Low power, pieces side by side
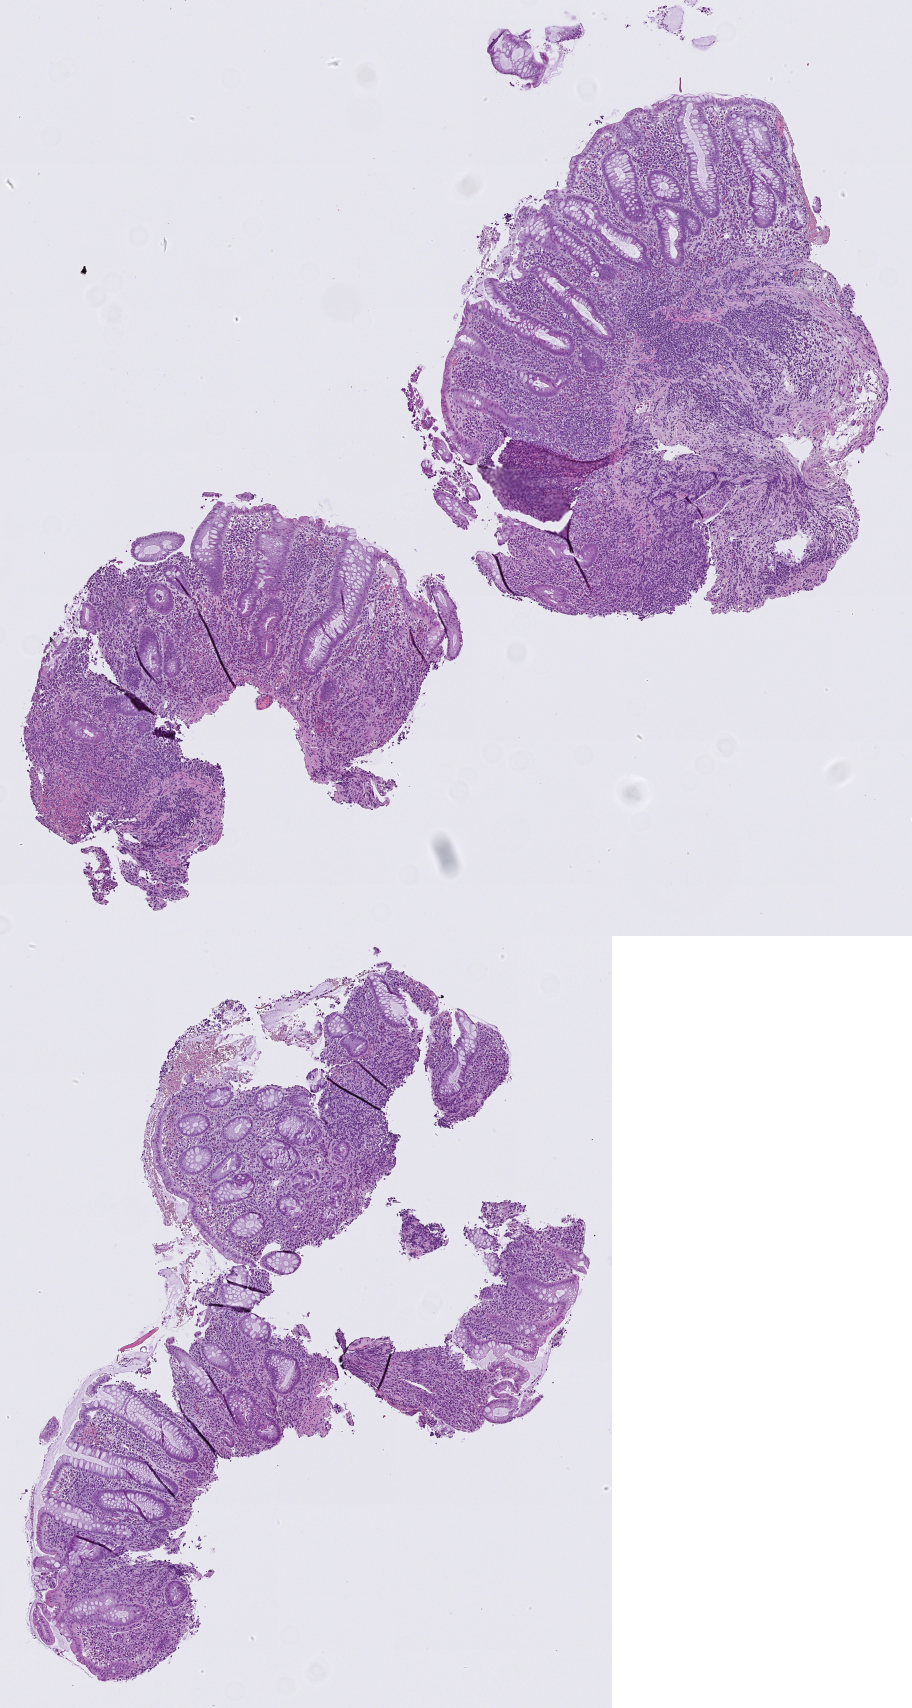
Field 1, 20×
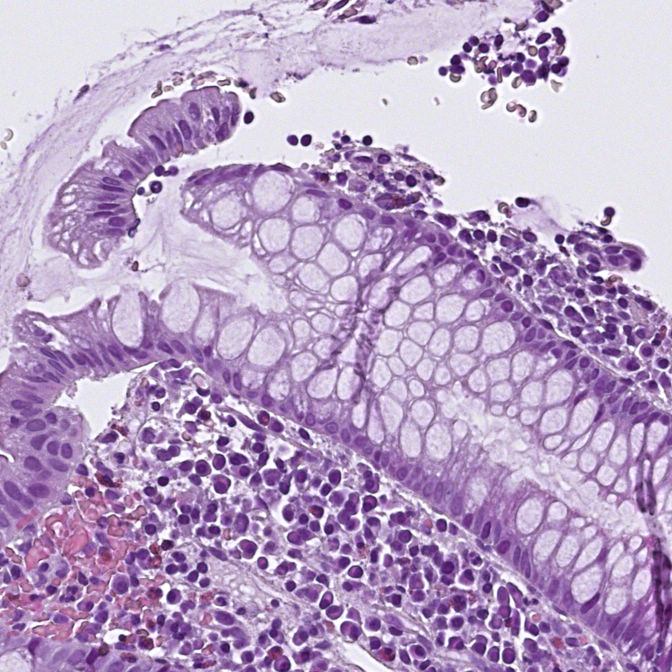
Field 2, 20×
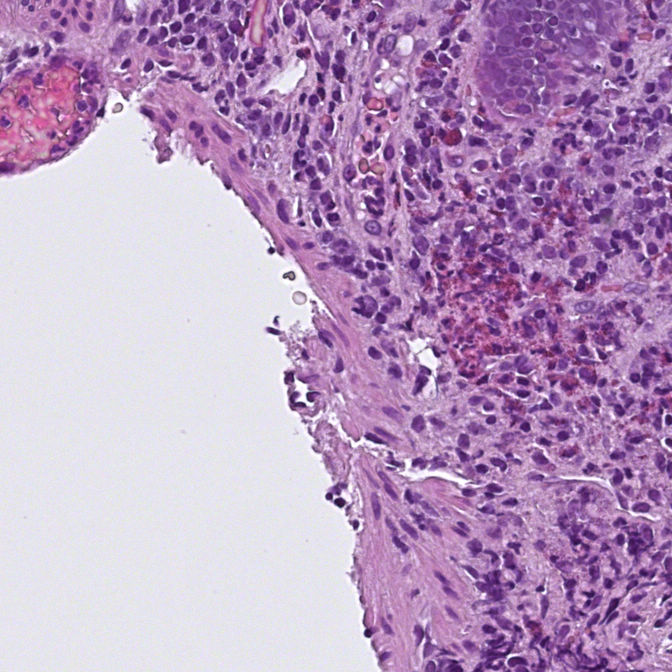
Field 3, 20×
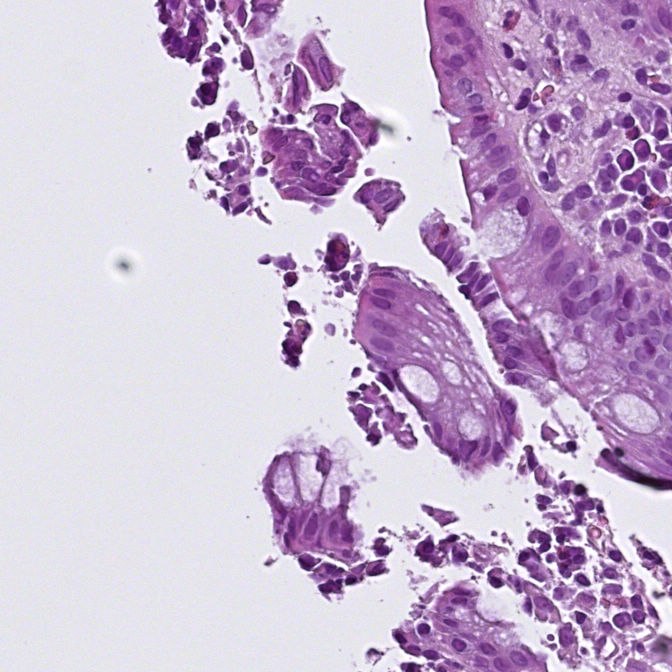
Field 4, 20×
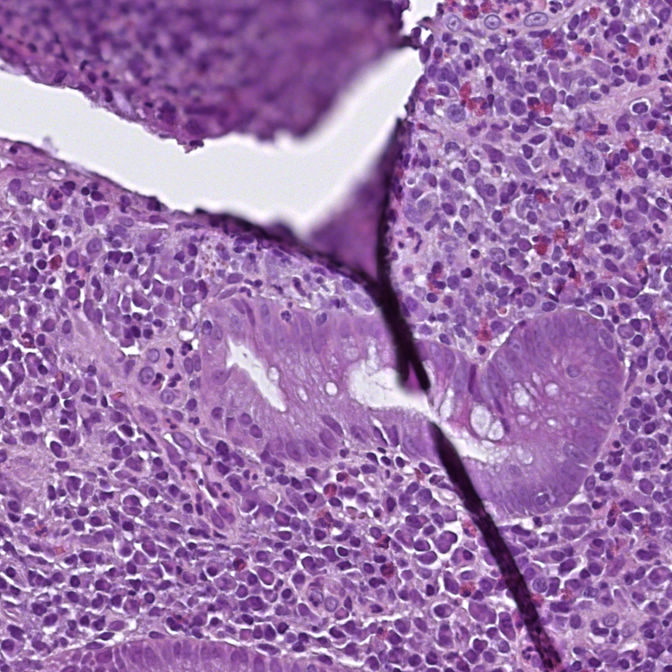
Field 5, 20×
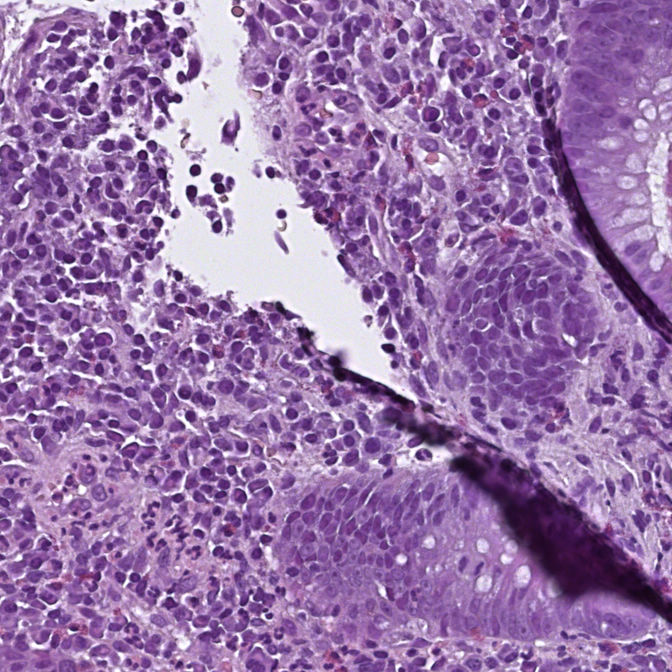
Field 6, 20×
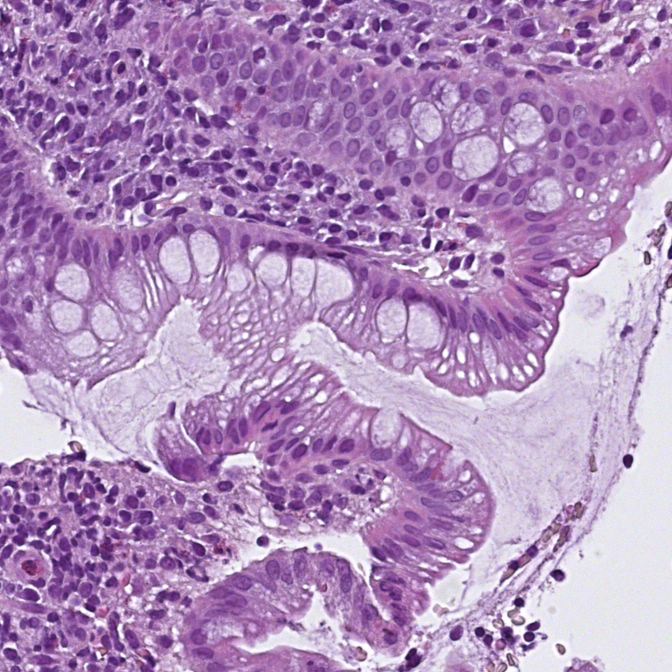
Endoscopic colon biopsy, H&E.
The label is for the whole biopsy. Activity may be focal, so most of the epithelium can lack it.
Active colitis: neutrophils are present within the epithelium.